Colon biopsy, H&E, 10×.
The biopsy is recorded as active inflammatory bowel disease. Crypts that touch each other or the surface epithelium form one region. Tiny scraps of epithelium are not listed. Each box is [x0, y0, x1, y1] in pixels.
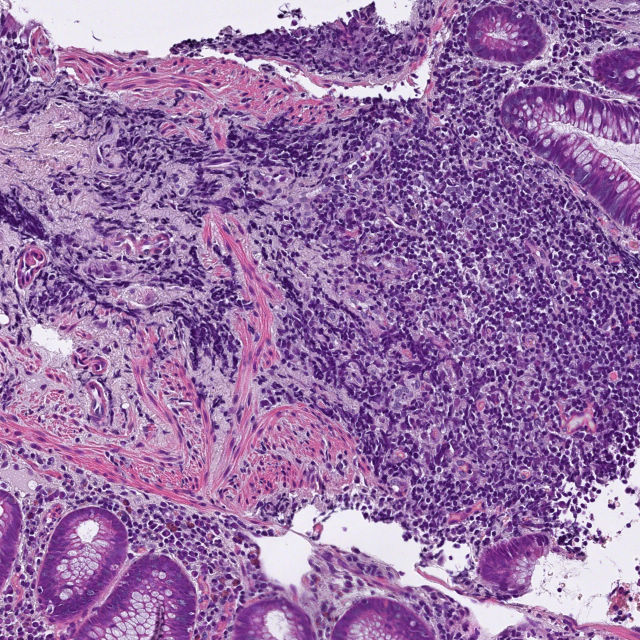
Epithelium makes up about 10% of the tissue, in 9 regions, 6 cut by the border.
Epithelium:
[467, 4, 547, 65]
[500, 86, 639, 236]
[592, 48, 639, 98]
[0, 489, 23, 593]
[38, 507, 128, 623]
[71, 555, 198, 639]
[232, 595, 316, 639]
[330, 597, 436, 639]
[479, 533, 553, 598]